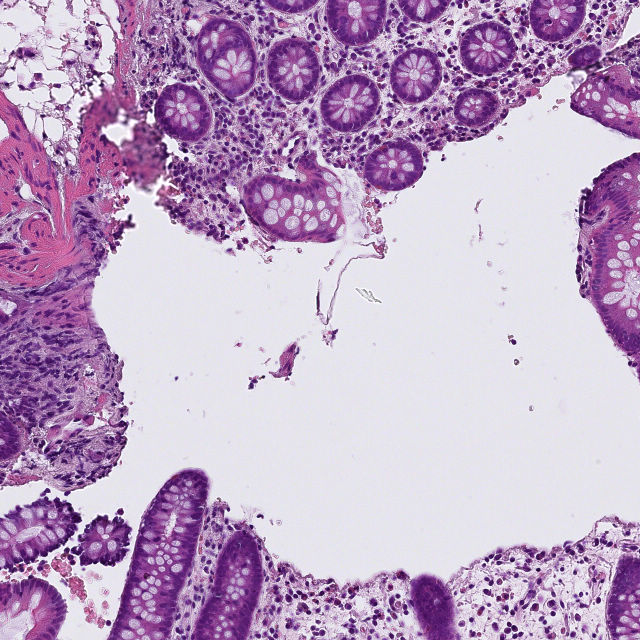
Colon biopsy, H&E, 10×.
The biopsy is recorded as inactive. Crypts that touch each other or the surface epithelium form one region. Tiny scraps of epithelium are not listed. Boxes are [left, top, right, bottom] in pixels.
Epithelium makes up about 35% of the tissue, in 23 regions, 14 cut by the border.
Epithelium:
[155, 83, 211, 142]
[194, 17, 259, 98]
[263, 0, 320, 15]
[267, 38, 321, 101]
[321, 75, 381, 133]
[326, 0, 388, 46]
[389, 48, 443, 105]
[397, 0, 452, 24]
[454, 88, 498, 127]
[460, 22, 518, 76]
[530, 0, 587, 43]
[569, 45, 639, 140]
[244, 154, 345, 244]
[364, 139, 424, 192]
[579, 152, 639, 381]
[0, 289, 26, 329]
[0, 498, 82, 572]
[0, 410, 22, 461]
[78, 469, 210, 639]
[0, 577, 68, 639]
[193, 532, 265, 639]
[412, 575, 458, 639]
[606, 556, 639, 639]